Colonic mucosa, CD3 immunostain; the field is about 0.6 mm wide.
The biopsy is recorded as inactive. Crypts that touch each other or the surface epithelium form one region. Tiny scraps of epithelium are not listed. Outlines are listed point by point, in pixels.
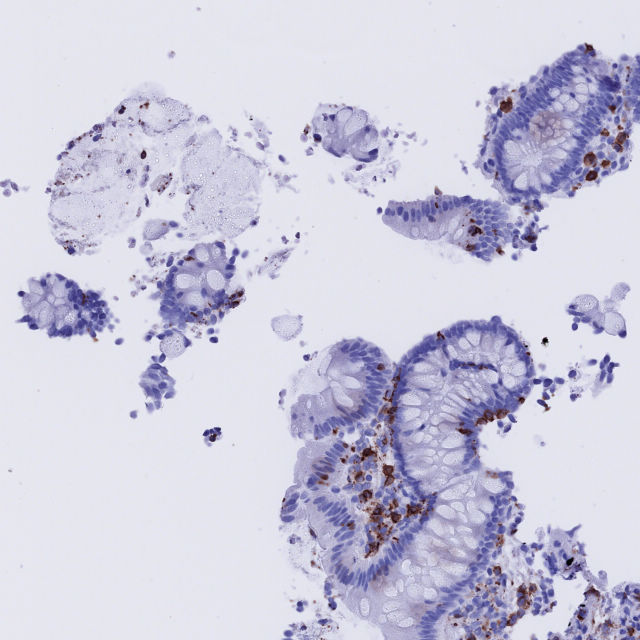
Epithelium makes up about 50% of the tissue, in 8 regions, 2 cut by the border.
Epithelium:
320,105 311,121 311,129 323,150 339,159 350,158 360,164 373,162 378,156 381,133 369,114 348,104
590,46 546,70 494,136 496,175 512,195 541,197 569,181 616,108 619,82
639,64 634,69 628,88 625,92 626,104 632,110 633,115 638,121 639,121
219,239 196,244 168,271 162,283 158,314 170,329 162,338 161,351 152,357 141,383 157,410 163,406 163,399 172,399 176,395 176,380 164,362 178,357 192,346 186,330 191,326 210,327 221,322 225,312 237,299 237,290 233,286 237,275 236,260 226,243
383,213 386,225 409,238 441,239 482,262 502,254 513,237 508,208 491,198 435,195 425,200 394,201
27,283 20,304 22,320 32,331 44,330 52,339 84,335 96,339 111,322 112,311 101,293 84,290 59,272 33,277
498,321 461,321 399,364 388,427 397,466 424,511 379,555 362,556 360,520 333,485 349,453 347,432 387,390 387,356 361,338 326,351 323,388 291,409 290,431 304,445 281,520 306,527 323,553 325,589 379,626 384,639 449,639 447,615 477,587 503,535 514,482 482,462 479,435 523,402 535,366 521,338
568,306 568,311 574,319 591,327 598,334 621,336 626,333 625,321 609,303 603,307 598,299 591,295 583,295